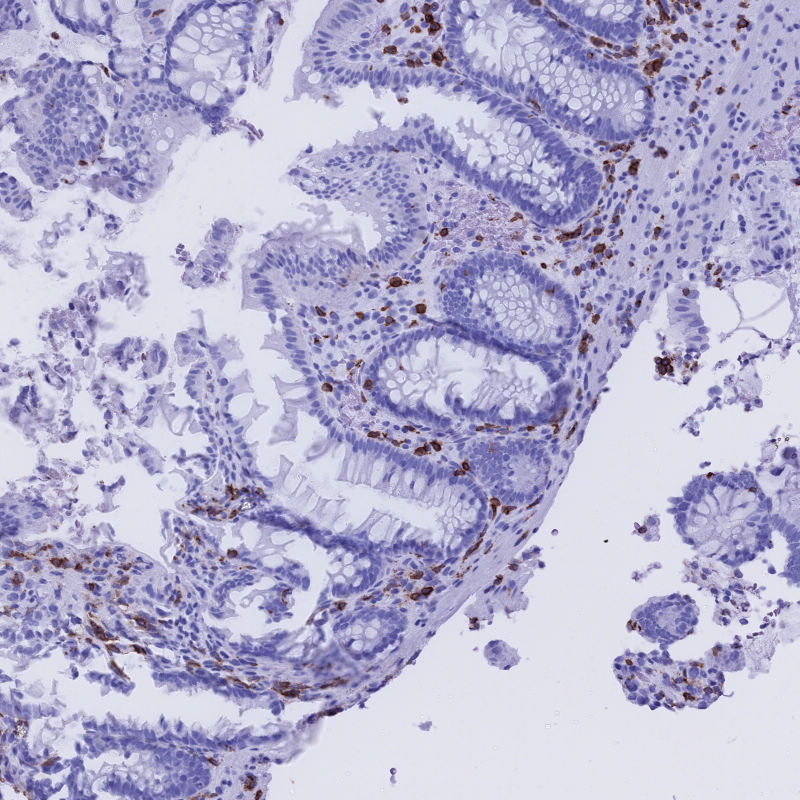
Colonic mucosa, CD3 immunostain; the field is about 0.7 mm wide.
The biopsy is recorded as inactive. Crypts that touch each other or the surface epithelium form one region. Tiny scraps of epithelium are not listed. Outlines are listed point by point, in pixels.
Epithelium makes up about 50% of the tissue, in 16 regions, 6 cut by the border.
Epithelium:
(0, 208) (29, 222) (34, 186) (73, 189) (97, 165) (82, 182) (92, 193) (150, 199) (183, 142) (205, 126) (219, 133) (245, 93) (263, 0) (199, 0) (175, 16) (176, 0) (46, 0) (59, 25) (107, 48) (107, 62) (51, 48) (29, 65) (18, 45) (40, 27) (35, 3) (0, 0) (0, 88) (23, 91) (0, 106) (0, 133) (17, 136) (0, 160)
(533, 0) (451, 0) (443, 19) (443, 47) (460, 75) (436, 67) (351, 59) (350, 44) (388, 0) (328, 0) (301, 46) (293, 89) (330, 107) (341, 106) (341, 88) (354, 89) (362, 82) (376, 99) (389, 90) (401, 105) (409, 102) (411, 88) (431, 87) (436, 95) (459, 101) (465, 97) (481, 106) (488, 119) (485, 128) (478, 131) (473, 120) (466, 125) (463, 118) (456, 127) (464, 139) (483, 142) (481, 157) (486, 162) (471, 163) (469, 151) (457, 144) (449, 127) (438, 128) (426, 113) (407, 116) (395, 129) (380, 121) (375, 128) (358, 131) (347, 143) (336, 142) (288, 172) (304, 193) (318, 201) (309, 206) (315, 218) (270, 232) (246, 256) (240, 270) (241, 307) (265, 312) (271, 324) (262, 347) (277, 352) (301, 375) (292, 381) (273, 378) (283, 411) (268, 443) (294, 442) (299, 412) (315, 418) (323, 432) (305, 451) (308, 462) (327, 455) (338, 457) (343, 451) (338, 482) (434, 508) (436, 530) (377, 509) (360, 524) (348, 523) (340, 530) (345, 516) (343, 498) (318, 497) (314, 507) (303, 514) (298, 506) (306, 506) (315, 497) (313, 487) (284, 455) (277, 472) (265, 474) (257, 464) (259, 443) (246, 437) (269, 406) (254, 399) (243, 416) (230, 411) (237, 396) (254, 392) (247, 369) (233, 376) (224, 372) (229, 362) (244, 357) (237, 339) (211, 339) (200, 310) (197, 324) (176, 335) (175, 361) (189, 367) (184, 384) (189, 397) (201, 400) (202, 379) (211, 368) (220, 392) (217, 411) (233, 438) (242, 473) (289, 502) (245, 514) (230, 527) (232, 537) (240, 543) (225, 555) (241, 563) (244, 570) (214, 590) (208, 606) (214, 623) (208, 629) (240, 656) (340, 671) (350, 661) (375, 660) (399, 645) (410, 622) (400, 611) (368, 606) (337, 618) (329, 632) (324, 621) (312, 619) (310, 629) (275, 629) (261, 636) (243, 633) (233, 639) (232, 631) (217, 623) (235, 618) (237, 605) (247, 608) (258, 598) (257, 607) (266, 622) (276, 624) (292, 615) (294, 593) (310, 588) (311, 577) (304, 564) (287, 554) (296, 538) (306, 538) (324, 550) (328, 564) (337, 568) (326, 572) (320, 596) (347, 600) (367, 592) (397, 559) (414, 557) (436, 565) (456, 561) (484, 529) (491, 497) (505, 507) (524, 507) (550, 486) (553, 456) (543, 443) (530, 437) (477, 440) (464, 457) (474, 474) (469, 476) (341, 425) (320, 390) (295, 315) (302, 304) (343, 309) (363, 279) (389, 272) (412, 256) (427, 237) (430, 224) (426, 187) (418, 171) (422, 157) (442, 161) (467, 183) (500, 197) (546, 228) (568, 226) (595, 207) (604, 188) (597, 163) (578, 153) (560, 133) (516, 101) (529, 104) (571, 134) (598, 144) (635, 142) (653, 128) (655, 91) (635, 67) (600, 56); excluding (327, 202) (328, 201) (338, 201) (343, 206) (345, 210) (349, 211) (353, 216) (355, 214) (357, 215) (363, 214) (365, 217) (370, 217) (373, 230) (380, 235) (377, 243) (374, 246) (367, 249) (364, 245) (362, 238) (362, 231) (359, 227) (357, 221) (352, 218) (345, 221) (345, 225) (342, 229) (334, 229) (332, 223) (333, 212) (328, 207)
(543, 0) (566, 20) (611, 42) (636, 41) (647, 25) (644, 0)
(139, 256) (133, 253) (117, 253) (105, 267) (99, 288) (101, 298) (113, 297) (121, 300) (129, 292) (133, 282) (146, 283) (146, 268)
(227, 218) (221, 218) (212, 225) (204, 238) (202, 249) (185, 268) (181, 280) (188, 287) (198, 289) (217, 285) (231, 268) (231, 255) (241, 229)
(572, 293) (520, 254) (467, 257) (441, 274) (434, 323) (384, 346) (367, 365) (362, 387) (395, 419) (442, 433) (463, 420) (502, 429) (553, 425) (569, 412) (573, 395) (558, 366) (581, 326); excluding (443, 344) (449, 346) (454, 352) (460, 350) (472, 359) (479, 359) (481, 361) (478, 371) (482, 378) (479, 384) (471, 391) (471, 396) (467, 401) (461, 396) (462, 392) (457, 387) (461, 385) (461, 381) (459, 379) (449, 379) (451, 374) (461, 372) (463, 368) (461, 366) (445, 367) (443, 365) (442, 354) (440, 352)
(98, 347) (97, 358) (103, 365) (127, 372) (130, 366) (140, 363) (139, 368) (145, 379) (161, 374) (168, 364) (168, 354) (160, 344) (155, 342) (150, 345) (137, 337) (112, 343) (102, 342)
(686, 279) (679, 281) (667, 295) (666, 319) (679, 346) (677, 354) (681, 362) (698, 366) (702, 354) (710, 349) (711, 330) (701, 314) (698, 286)
(0, 497) (0, 542) (19, 541) (28, 534) (43, 533) (59, 521) (53, 508) (38, 496) (8, 492)
(116, 388) (102, 403) (104, 420) (114, 429) (122, 430) (130, 423) (137, 429) (149, 429) (159, 418) (174, 435) (182, 436) (187, 430) (191, 434) (207, 436) (203, 452) (188, 454) (182, 448) (172, 457) (177, 466) (171, 471) (182, 477) (186, 483) (186, 493) (190, 495) (197, 491) (211, 475) (217, 459) (217, 440) (213, 428) (196, 413) (192, 405) (179, 406) (171, 402) (171, 389) (165, 384) (148, 387) (132, 407) (126, 405) (126, 391)
(105, 439) (104, 444) (112, 461) (119, 462) (134, 456) (151, 476) (164, 473) (165, 457) (137, 431) (125, 435) (111, 433)
(799, 453) (790, 447) (780, 455) (785, 478) (772, 493) (747, 470) (695, 477) (670, 510) (682, 542) (711, 563) (738, 569) (771, 550) (776, 532) (786, 544) (783, 574) (799, 588)
(696, 601) (679, 592) (653, 598) (637, 609) (633, 624) (651, 643) (671, 646) (694, 633) (700, 615)
(0, 667) (0, 716) (19, 724) (12, 752) (24, 770) (22, 787) (35, 799) (190, 799) (211, 785) (212, 769) (178, 744) (234, 752) (299, 738) (275, 692) (203, 670) (155, 669) (151, 676) (170, 693) (211, 691) (241, 714) (265, 709) (274, 719) (258, 728) (221, 719) (206, 728) (163, 716) (154, 724) (111, 713) (101, 720) (81, 712) (63, 717) (64, 703) (41, 701) (38, 682)
(63, 646) (64, 657) (77, 665) (89, 665) (96, 657) (96, 654) (92, 649) (78, 642) (71, 641)
(84, 674) (86, 680) (100, 685) (99, 690) (103, 695) (106, 695) (111, 691) (116, 691) (121, 694) (129, 694) (135, 688) (135, 685) (131, 681) (108, 673) (89, 670)